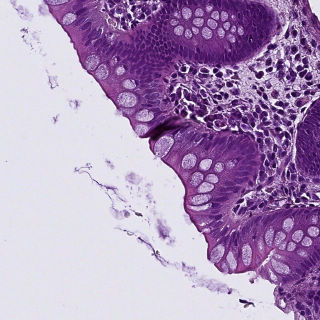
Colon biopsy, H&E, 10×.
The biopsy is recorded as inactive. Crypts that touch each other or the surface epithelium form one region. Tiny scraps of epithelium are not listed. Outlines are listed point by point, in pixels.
Epithelium:
43,0 83,68 182,182 184,208 217,270 256,273 284,287 319,269 319,207 235,218 234,203 260,164 257,146 246,135 180,119 165,99 166,78 179,62 223,67 258,54 276,28 270,7 250,0 170,0 147,21 122,31 108,23 98,0
319,99 299,125 296,138 298,167 310,177 319,179
Epithelium makes up about 55% of the tissue, in 2 regions, 2 cut by the border.